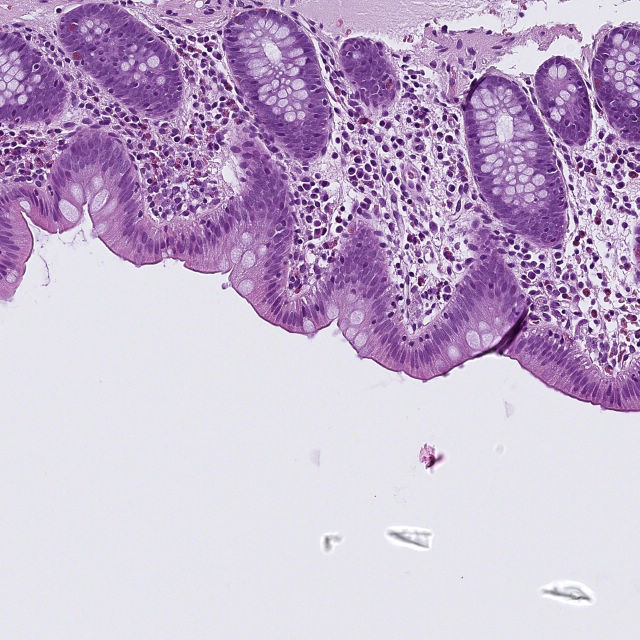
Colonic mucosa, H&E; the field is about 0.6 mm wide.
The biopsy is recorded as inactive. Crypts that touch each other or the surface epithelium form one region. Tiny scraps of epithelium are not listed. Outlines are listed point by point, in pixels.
Epithelium:
0,32 0,122 19,126 50,123 65,109 68,92 64,83 22,38
61,19 63,47 114,97 153,118 181,105 185,84 177,56 127,11 90,2
246,8 224,31 231,73 280,144 296,159 312,161 326,146 332,110 314,45 281,12
347,40 339,58 359,97 372,108 389,106 396,98 400,84 388,58 379,46 364,37
486,74 461,106 472,172 499,219 542,247 559,248 569,201 552,140 520,87
554,55 535,75 540,107 548,124 559,137 580,145 587,140 593,126 591,100 584,79 573,62 564,56
621,26 598,46 592,78 610,124 622,139 639,145 639,30
0,187 0,302 11,298 23,279 34,241 31,227 61,233 79,225 86,213 101,241 137,266 172,259 215,274 238,252 235,288 264,320 306,336 333,322 343,325 345,337 361,356 393,372 429,381 466,361 495,354 517,361 569,397 609,411 639,413 639,357 618,375 607,376 568,335 532,325 524,293 486,234 474,237 473,264 453,299 418,336 411,336 402,321 381,243 365,224 350,229 321,280 302,294 292,294 287,289 295,230 290,190 252,135 237,135 231,146 243,175 240,192 177,226 158,226 145,213 125,149 100,131 78,134 57,160 46,189
Epithelium makes up about 50% of the tissue, in 8 regions, 3 cut by the border.